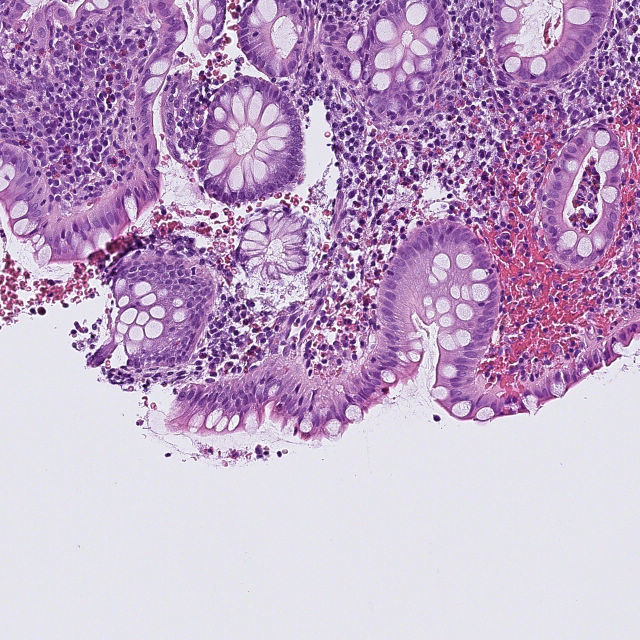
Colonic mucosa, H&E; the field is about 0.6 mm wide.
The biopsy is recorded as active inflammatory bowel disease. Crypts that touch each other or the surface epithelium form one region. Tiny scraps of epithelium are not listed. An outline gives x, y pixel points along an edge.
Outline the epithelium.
(227, 0) (186, 0) (183, 7) (175, 3) (177, 0) (148, 0) (159, 22) (160, 43) (143, 70) (134, 104) (136, 133) (143, 157) (142, 173) (98, 206) (76, 216) (52, 219) (46, 213) (43, 192) (27, 157) (0, 144) (0, 172) (7, 168) (12, 170) (11, 175) (4, 176) (7, 185) (0, 190) (0, 201) (13, 235) (29, 242) (36, 254) (48, 249) (52, 263) (90, 260) (101, 253) (98, 246) (101, 234) (117, 237) (153, 206) (163, 186) (162, 154) (154, 132) (154, 102) (159, 99) (168, 149) (173, 158) (183, 164) (185, 161) (176, 144) (176, 118) (192, 78) (186, 72) (177, 71) (183, 60) (179, 47) (187, 39) (188, 23) (194, 20) (199, 50) (204, 53) (212, 50) (224, 28)
(7, 21) (20, 37) (33, 39) (38, 45) (45, 46) (53, 23) (64, 26) (81, 25) (93, 16) (109, 15) (121, 0) (85, 0) (73, 14) (53, 2) (38, 8) (28, 18) (25, 17) (31, 8) (28, 0) (14, 0) (7, 15)
(252, 76) (239, 76) (217, 92) (198, 136) (198, 176) (213, 198) (231, 206) (285, 191) (306, 162) (303, 126) (291, 100); excluding (250, 127) (254, 130) (256, 134) (255, 142) (248, 152) (239, 154) (234, 146) (237, 140) (237, 136) (242, 129) (245, 127)
(236, 27) (242, 52) (268, 77) (289, 77) (319, 45) (329, 66) (392, 119) (411, 113) (438, 77) (449, 32) (438, 0) (389, 0) (365, 26) (326, 23) (319, 32) (297, 0) (254, 0); excluding (280, 18) (288, 18) (291, 21) (293, 32) (296, 36) (292, 49) (285, 57) (278, 52) (278, 48) (272, 38) (274, 24)
(496, 65) (507, 75) (525, 82) (543, 84) (561, 79) (590, 51) (602, 32) (612, 0) (560, 0) (562, 31) (547, 51) (524, 56) (517, 50) (515, 39) (520, 34) (523, 10) (528, 4) (525, 0) (492, 0)
(600, 123) (582, 129) (562, 151) (541, 198) (543, 236) (551, 251) (577, 270) (610, 251) (626, 206) (622, 146); excluding (613, 154) (614, 162) (604, 172) (603, 184) (605, 190) (614, 191) (611, 200) (604, 196) (601, 198) (601, 214) (592, 228) (586, 225) (570, 225) (564, 217) (564, 211) (579, 171) (583, 168) (590, 172) (595, 171) (604, 155)
(210, 274) (167, 251) (136, 251) (115, 262) (107, 279) (117, 321) (126, 330) (111, 329) (107, 342) (86, 364) (101, 366) (120, 344) (127, 365) (135, 369) (186, 363) (215, 301)
(639, 321) (604, 343) (577, 346) (570, 363) (535, 384) (486, 392) (477, 383) (478, 366) (497, 322) (498, 265) (474, 233) (440, 219) (412, 233) (386, 264) (377, 345) (346, 380) (326, 391) (313, 389) (295, 371) (268, 360) (244, 377) (176, 389) (170, 422) (183, 432) (222, 436) (245, 430) (250, 417) (261, 425) (268, 406) (269, 419) (305, 440) (329, 438) (333, 423) (337, 431) (346, 430) (355, 420) (351, 412) (367, 413) (391, 388) (418, 375) (425, 351) (417, 321) (438, 327) (434, 387) (446, 395) (437, 403) (457, 420) (488, 422) (526, 413) (531, 404) (541, 407) (621, 355) (616, 345) (623, 349) (639, 338)
(284, 204) (265, 205) (262, 213) (243, 228) (236, 251) (245, 268) (261, 271) (273, 282) (297, 276) (307, 268) (310, 258) (310, 224)
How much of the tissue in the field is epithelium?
About 40%.